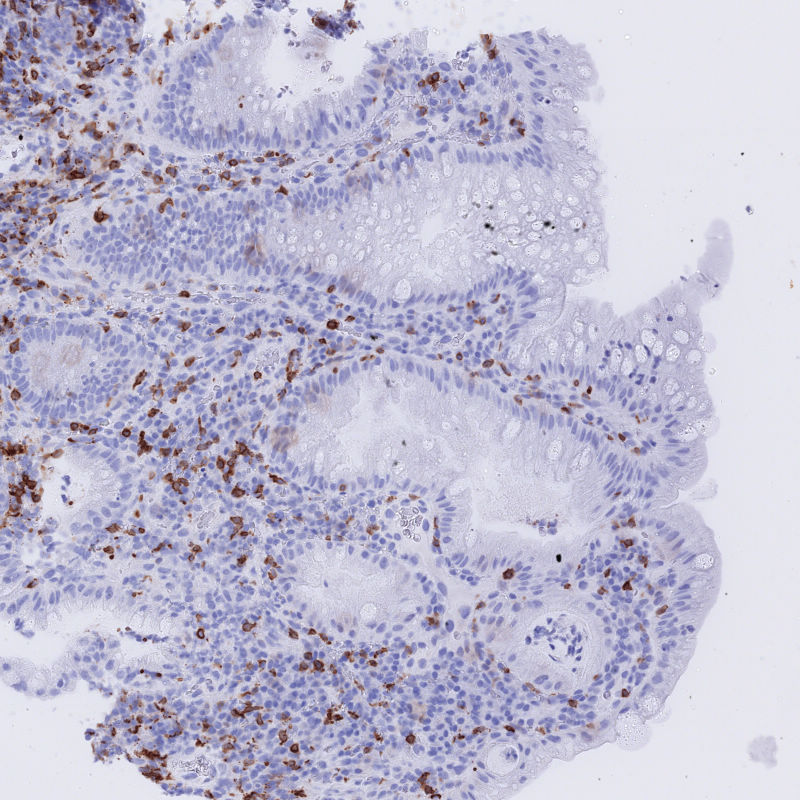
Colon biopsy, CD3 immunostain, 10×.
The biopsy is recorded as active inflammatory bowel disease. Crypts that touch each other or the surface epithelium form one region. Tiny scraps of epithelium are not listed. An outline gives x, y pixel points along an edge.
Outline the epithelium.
(543, 29) (496, 40) (529, 124) (515, 145) (405, 145) (333, 180) (136, 204) (67, 244) (87, 275) (176, 296) (196, 279) (300, 281) (388, 314) (474, 307) (505, 293) (516, 305) (498, 355) (506, 374) (568, 383) (592, 407) (652, 433) (657, 453) (636, 458) (567, 411) (506, 395) (487, 373) (404, 355) (334, 366) (294, 385) (277, 408) (269, 457) (323, 496) (390, 491) (432, 506) (437, 569) (496, 577) (513, 591) (513, 614) (493, 636) (501, 657) (558, 698) (590, 689) (611, 659) (617, 623) (576, 594) (577, 549) (474, 528) (471, 490) (451, 493) (491, 453) (568, 484) (591, 526) (642, 532) (672, 565) (643, 685) (588, 723) (505, 743) (495, 760) (487, 749) (438, 799) (505, 799) (553, 759) (636, 741) (687, 668) (721, 585) (713, 530) (677, 500) (707, 468) (715, 413) (701, 319) (677, 287) (621, 316) (608, 302) (567, 297) (568, 285) (607, 271) (603, 173) (575, 103) (597, 71) (583, 43); excluding (537, 617) (565, 609) (586, 618) (591, 629) (589, 637) (595, 643) (582, 667) (567, 670) (555, 657) (523, 644) (529, 626); excluding (364, 389) (369, 392) (369, 399) (367, 402) (370, 404) (370, 409) (375, 416) (372, 420) (371, 428) (379, 426) (380, 430) (378, 432) (374, 430) (370, 437) (370, 441) (364, 445) (360, 454) (363, 459) (363, 464) (359, 468) (354, 466) (352, 468) (337, 470) (336, 467) (345, 462) (347, 455) (346, 451) (336, 440) (336, 436) (342, 427) (351, 423) (353, 420) (356, 422) (359, 419) (361, 411) (357, 409) (353, 413) (352, 408) (359, 403) (360, 391); excluding (456, 223) (456, 228) (450, 229) (445, 233) (440, 233) (434, 241) (425, 248) (421, 246) (420, 239) (414, 239) (412, 237) (413, 235) (416, 235) (420, 232) (425, 217) (429, 218) (437, 213) (442, 214) (445, 228) (452, 222)
(151, 128) (162, 142) (190, 153) (320, 151) (367, 128) (396, 67) (431, 52) (428, 30) (366, 44) (371, 55) (353, 84) (302, 100) (290, 120) (286, 107) (273, 105) (283, 93) (267, 86) (259, 63) (277, 33) (275, 21) (259, 9) (241, 20) (229, 15) (165, 68)
(156, 352) (109, 323) (46, 319) (8, 345) (7, 388) (19, 408) (55, 430) (121, 400) (154, 367)
(0, 475) (0, 615) (15, 632) (31, 639) (35, 628) (47, 628) (50, 614) (62, 618) (62, 606) (68, 612) (100, 606) (118, 619) (148, 618) (161, 630) (161, 599) (137, 579) (119, 581) (104, 561) (93, 559) (133, 496) (135, 471) (119, 453) (93, 438) (67, 440) (74, 465) (90, 479) (68, 527) (70, 542) (55, 539) (61, 523) (43, 517) (41, 507) (18, 511)
(144, 669) (133, 659) (125, 662) (121, 642) (115, 635) (96, 628) (87, 629) (67, 645) (50, 669) (38, 668) (22, 658) (0, 656) (3, 682) (27, 697) (41, 700) (73, 692) (78, 680) (85, 681) (90, 691) (108, 698) (112, 690) (105, 684) (107, 677) (130, 685) (144, 674)
(273, 559) (285, 603) (309, 627) (339, 643) (417, 639) (446, 613) (445, 584) (390, 552) (361, 547) (338, 534) (306, 536)
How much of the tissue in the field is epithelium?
About 50%.